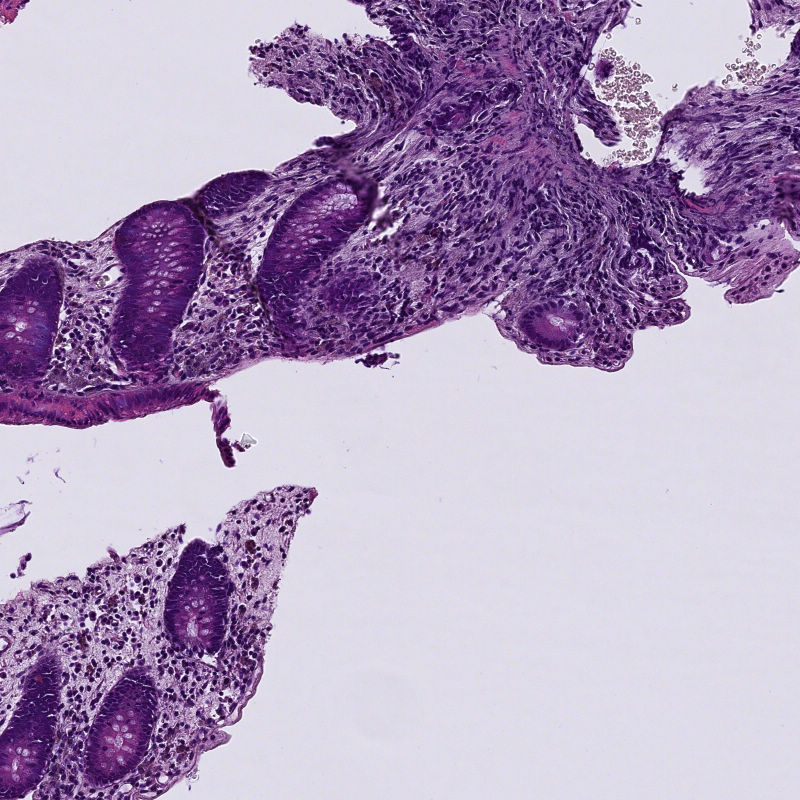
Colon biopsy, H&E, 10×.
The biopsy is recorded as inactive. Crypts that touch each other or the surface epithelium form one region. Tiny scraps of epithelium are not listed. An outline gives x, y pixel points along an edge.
Epithelium makes up about 20% of the tissue, in 9 regions, 3 cut by the border.
Epithelium:
265,172 224,175 191,198 147,204 123,221 114,240 124,286 113,345 128,365 138,368 169,352 204,269 204,222 240,213 269,185
370,179 329,178 302,193 274,227 255,284 282,331 296,331 297,290 374,212 378,191
244,450 236,442 232,445 223,437 231,423 228,410 218,393 202,382 154,385 103,393 92,398 37,394 24,397 0,392 0,424 57,426 74,430 129,421 203,401 211,410 216,445 228,467 234,465 233,447
47,257 30,259 0,294 0,372 18,384 43,375 59,326 64,271
371,285 363,278 340,279 327,289 326,302 336,312 350,312 364,307 369,302
523,312 519,320 522,332 538,346 553,351 575,347 590,330 585,309 561,299 544,299
198,539 177,564 165,599 164,625 183,652 211,656 222,645 234,584 220,549
55,653 41,657 30,669 17,709 0,737 0,799 17,799 30,792 52,753 63,690 63,665
141,666 119,679 94,719 84,754 84,775 94,786 123,779 148,751 157,722 159,692 154,678